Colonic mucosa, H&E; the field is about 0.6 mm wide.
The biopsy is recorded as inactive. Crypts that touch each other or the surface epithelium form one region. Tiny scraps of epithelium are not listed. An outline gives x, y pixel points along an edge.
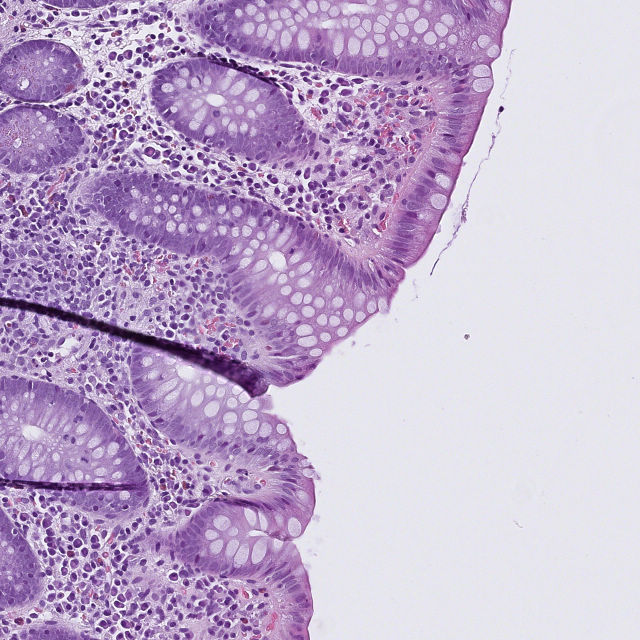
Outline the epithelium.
58,41 29,40 0,58 0,90 26,102 0,115 0,167 17,175 58,168 85,141 73,120 43,104 73,91 84,74 77,54
39,0 62,9 92,10 112,3 147,0
513,0 224,0 187,12 199,37 251,58 435,88 434,144 366,256 255,199 158,173 107,173 82,193 122,233 213,259 225,295 265,347 261,367 140,336 130,375 163,434 228,466 262,469 266,481 260,495 218,498 176,529 150,531 143,549 207,574 265,583 280,599 275,639 310,639 312,587 294,540 312,518 313,467 269,411 267,391 306,378 388,309 426,252 479,128
152,81 157,113 195,141 263,162 317,155 318,133 272,79 250,66 213,56 184,59
1,377 0,474 5,481 54,492 71,506 112,521 132,517 150,486 112,420 93,401 66,386
0,507 0,608 17,609 38,599 45,578 30,545
23,634 24,639 98,639 66,625 54,623 36,625
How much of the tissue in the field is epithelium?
About 50%.